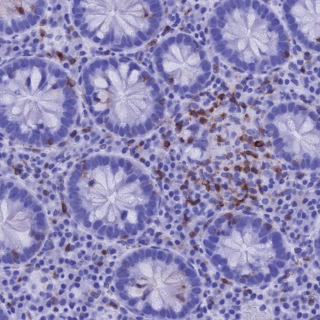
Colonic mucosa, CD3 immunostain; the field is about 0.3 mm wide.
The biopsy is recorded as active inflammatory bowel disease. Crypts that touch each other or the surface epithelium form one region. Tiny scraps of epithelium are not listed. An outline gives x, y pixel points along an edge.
Epithelium makes up about 45% of the tissue, in 12 regions, 8 cut by the border.
Epithelium:
16,60 0,69 0,128 20,144 54,146 74,125 78,112 74,84 51,62
0,34 14,35 36,25 44,16 47,0 0,0
72,17 84,36 98,45 116,50 134,48 152,38 164,17 161,0 74,0
91,62 81,80 84,98 97,123 120,137 140,137 161,123 165,98 150,73 128,59
169,37 156,47 155,69 175,92 199,95 211,77 211,64 199,42 185,34
217,7 209,20 214,47 226,61 242,71 262,73 288,59 288,36 269,7 255,0 229,0
272,109 264,120 263,132 277,156 298,170 319,168 319,115 297,103 284,103
286,0 284,15 290,31 303,46 319,53 319,0
0,178 0,264 18,265 41,248 47,233 45,211 28,190
82,161 67,183 67,201 80,224 113,240 136,234 150,222 159,195 142,168 114,156
122,261 115,288 134,313 184,319 201,303 201,276 179,256 163,249 142,249
219,217 204,241 213,265 229,279 247,286 272,282 289,258 280,233 259,217